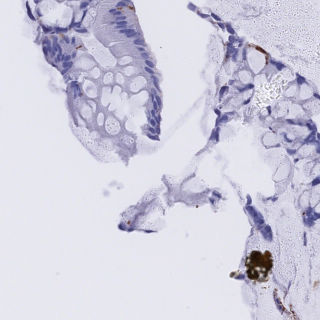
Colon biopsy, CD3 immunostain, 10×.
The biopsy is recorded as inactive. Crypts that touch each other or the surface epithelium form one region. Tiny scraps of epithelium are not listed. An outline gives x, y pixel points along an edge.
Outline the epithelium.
(31, 0) (29, 16) (37, 25) (37, 44) (46, 63) (61, 76) (73, 127) (110, 142) (120, 157) (129, 159) (139, 151) (139, 137) (105, 97) (119, 93) (132, 99) (144, 92) (146, 121) (140, 131) (159, 142) (162, 74) (134, 2)
(192, 6) (197, 16) (224, 34) (215, 57) (210, 107) (215, 117) (208, 131) (215, 128) (222, 135) (232, 127) (231, 121) (241, 120) (255, 129) (255, 138) (266, 151) (279, 153) (278, 165) (286, 175) (274, 183) (272, 195) (262, 195) (259, 201) (265, 207) (276, 205) (294, 190) (302, 239) (311, 241) (319, 228) (319, 130) (313, 118) (319, 109) (318, 88) (283, 58) (240, 35) (235, 23) (217, 10)
(249, 196) (245, 200) (243, 210) (251, 227) (249, 239) (251, 241) (263, 241) (271, 244) (276, 239) (275, 230) (268, 221) (266, 215)
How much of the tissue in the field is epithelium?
About 60%.